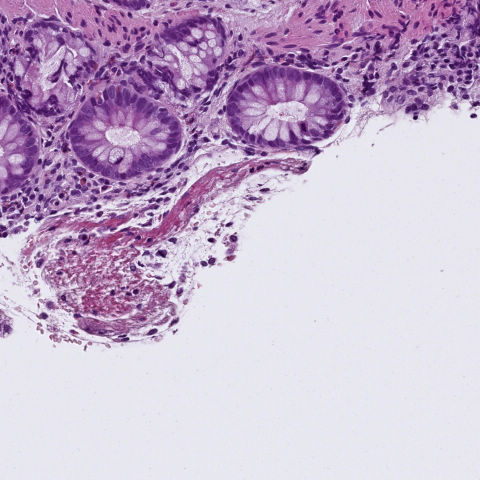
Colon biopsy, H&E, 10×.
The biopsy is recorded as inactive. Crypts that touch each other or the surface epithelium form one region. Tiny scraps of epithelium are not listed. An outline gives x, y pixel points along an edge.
Epithelium:
0,93 0,196 18,189 29,177 38,161 40,146 38,135 22,110
43,19 34,22 23,36 13,79 29,111 51,117 58,113 67,96 96,71 101,51 88,31 75,31
220,19 191,13 165,22 154,34 141,77 148,87 166,90 165,105 120,85 96,93 83,105 69,129 83,164 104,177 126,181 164,164 179,150 183,130 173,102 199,97 216,85 231,36
227,99 227,121 242,140 283,152 308,151 331,137 347,111 343,92 334,81 292,67 264,67 242,80
Epithelium makes up about 30% of the tissue, in 4 regions, 1 cut by the border.